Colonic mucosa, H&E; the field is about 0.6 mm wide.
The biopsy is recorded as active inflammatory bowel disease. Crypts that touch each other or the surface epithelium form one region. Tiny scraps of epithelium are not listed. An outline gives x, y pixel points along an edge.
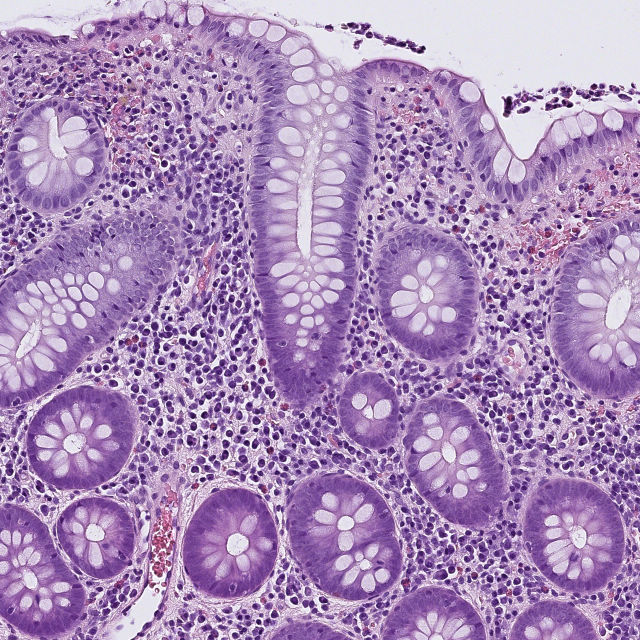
Epithelium makes up about 45% of the tissue, in 16 regions, 7 cut by the border.
Epithelium:
0,33 0,59 12,48 92,49 132,32 184,31 252,76 258,107 248,193 254,282 268,363 279,391 298,409 317,399 336,374 357,286 360,206 374,152 371,99 378,85 425,84 436,90 468,142 478,184 504,204 531,200 585,158 639,146 638,110 619,110 618,127 606,123 605,113 593,113 594,129 581,128 563,143 548,131 522,160 524,175 515,181 509,169 496,170 497,157 509,144 484,95 469,99 463,94 470,78 410,60 380,58 329,75 312,62 311,78 299,81 283,41 254,35 251,17 203,7 201,20 193,23 190,6 178,0 153,5 150,13 143,7 136,14 91,21 72,36 25,28; excluding 320,126 322,131 317,155 318,163 314,169 316,176 312,180 310,246 309,255 306,257 298,243 300,186 288,176 289,173 301,173 299,165 305,161 306,155 293,153 290,146 281,139 281,132 284,129 301,132 307,127
63,99 46,100 28,112 7,152 15,192 46,214 62,212 90,193 106,163 105,138 91,114; excluding 48,109 52,109 54,111 57,121 57,134 60,137 74,132 84,132 87,136 78,145 67,147 65,149 67,155 64,158 56,157 50,147 51,122 46,116 46,111
165,217 134,210 60,230 4,285 2,409 31,402 67,379 166,289 181,235
395,230 376,259 383,322 407,349 432,362 446,361 468,344 474,330 480,285 476,266 438,231
639,215 608,222 568,250 551,314 551,345 566,374 586,391 613,401 639,391 639,321 625,319 612,340 612,332 599,326 600,309 581,297 611,298 600,288 609,283 604,261 617,275 628,270 637,278 639,295
365,373 347,384 339,401 340,422 351,439 378,449 397,438 401,405 394,390 380,376
0,508 0,615 32,638 60,638 81,620 85,591 46,526 23,507
116,391 70,389 37,413 26,450 40,478 66,491 88,490 122,469 137,428 129,402
87,497 63,512 57,532 72,562 87,574 103,580 117,575 129,564 138,536 125,507 102,497
244,488 227,488 207,499 183,537 187,576 194,587 213,598 230,600 252,593 267,579 278,558 280,542 273,517 264,502
309,479 293,495 287,519 291,546 306,573 324,592 350,602 369,600 391,588 403,555 392,512 382,497 347,476
433,398 419,406 408,426 406,469 443,517 480,527 506,499 505,470 475,415 452,398
548,481 527,505 526,549 541,572 562,589 573,593 599,590 615,575 624,557 625,532 618,510 601,489 588,482
270,639 352,639 317,621 292,621
383,628 383,639 431,639 435,635 442,639 487,639 472,605 441,587 428,587 404,599
510,635 510,639 598,639 594,627 584,614 563,601 555,600 538,603 525,611